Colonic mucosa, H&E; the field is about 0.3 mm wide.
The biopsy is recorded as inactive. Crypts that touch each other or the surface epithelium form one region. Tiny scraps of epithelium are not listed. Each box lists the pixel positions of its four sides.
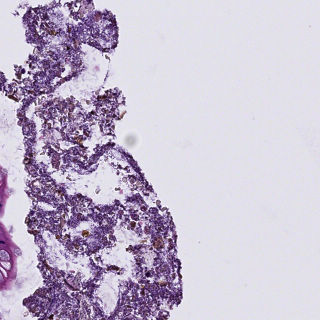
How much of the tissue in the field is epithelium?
Under 5%.
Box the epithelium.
left=0, top=164, right=18, bottom=292